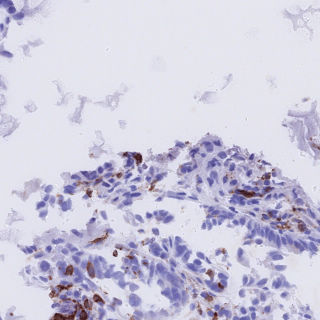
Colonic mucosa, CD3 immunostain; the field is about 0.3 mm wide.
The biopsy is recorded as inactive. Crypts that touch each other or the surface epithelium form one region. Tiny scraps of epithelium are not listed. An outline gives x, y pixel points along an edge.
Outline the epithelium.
3,33 6,34 8,32 9,25 12,21 22,22 39,14 42,10 42,6 39,4 32,5 28,0 23,0 21,3 14,0 0,0 0,14 3,17
69,257 71,264 91,280 110,279 124,291 132,308 126,319 173,319 190,302 181,276 171,266 138,249 127,250 117,270 106,258 84,250; excluding 137,283 141,282 150,285 155,282 161,288 161,294 169,300 169,307 166,309 163,308 158,310 144,310 142,307 142,299 135,293 135,291 139,288
206,203 203,206 205,214 203,228 210,231 223,223 226,224 227,228 234,228 237,231 239,227 244,227 246,231 241,238 243,245 267,246 271,248 263,262 270,271 270,277 261,278 256,270 251,268 249,273 242,276 242,283 245,286 258,290 273,289 289,295 297,287 295,284 290,283 283,274 287,265 279,262 290,253 300,255 307,252 308,255 317,255 319,252 319,234 306,238 302,235 278,230 248,215 229,210 218,204
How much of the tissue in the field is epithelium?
About 20%.